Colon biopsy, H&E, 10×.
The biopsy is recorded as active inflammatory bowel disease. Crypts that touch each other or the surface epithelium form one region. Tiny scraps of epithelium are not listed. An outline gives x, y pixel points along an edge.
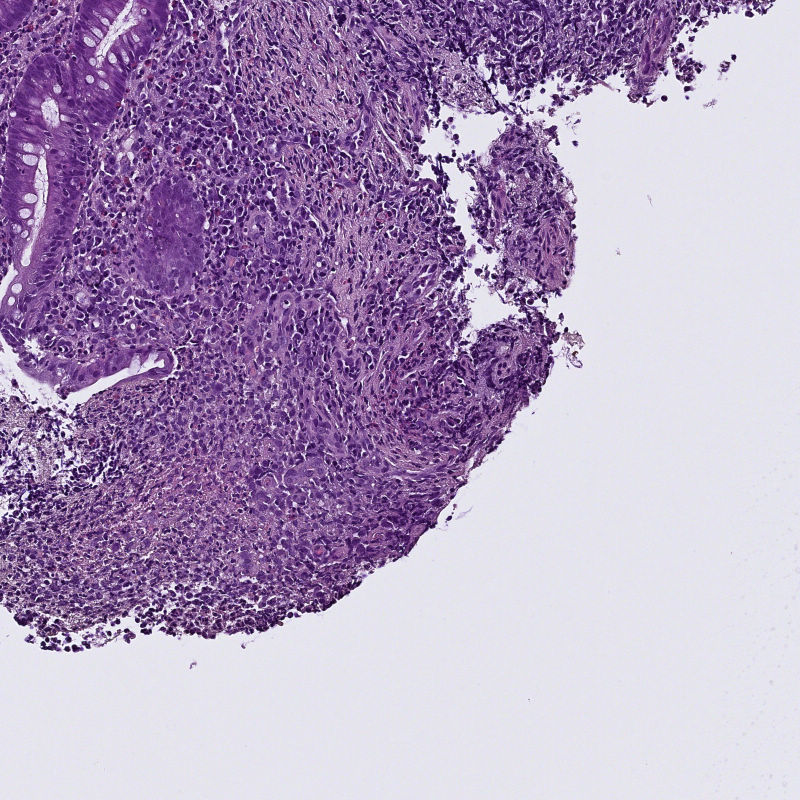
Epithelium makes up about 10% of the tissue, in 3 regions, 2 cut by the border.
Epithelium:
(167, 0) (86, 0) (67, 53) (37, 57) (12, 102) (1, 203) (2, 242) (16, 274) (0, 303) (0, 331) (22, 371) (63, 399) (129, 367) (135, 356) (140, 365) (149, 355) (164, 364) (134, 375) (135, 382) (164, 378) (174, 364) (169, 349) (156, 344) (124, 348) (92, 364) (27, 346) (39, 333) (76, 225) (88, 148) (112, 123) (131, 74) (164, 34)
(35, 0) (0, 0) (0, 37) (6, 32) (13, 30) (31, 13)
(178, 177) (152, 191) (138, 227) (139, 270) (146, 281) (166, 293) (183, 287) (204, 259) (206, 214) (192, 186)